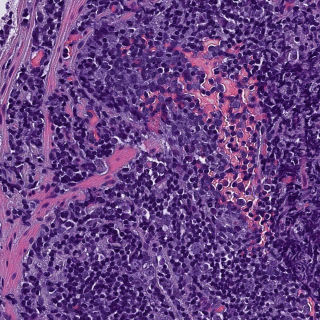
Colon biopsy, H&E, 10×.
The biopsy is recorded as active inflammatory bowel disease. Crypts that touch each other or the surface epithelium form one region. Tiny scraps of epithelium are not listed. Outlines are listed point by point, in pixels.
There is no epithelium in this field.